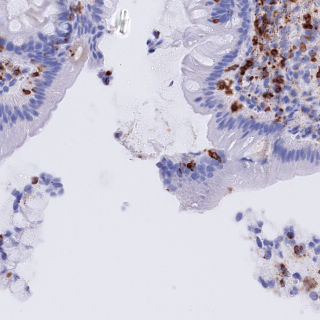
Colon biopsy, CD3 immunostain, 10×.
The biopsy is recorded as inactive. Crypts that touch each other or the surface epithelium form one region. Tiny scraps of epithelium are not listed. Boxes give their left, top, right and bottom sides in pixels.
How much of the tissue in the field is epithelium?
About 55%.
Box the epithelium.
left=0, top=0, right=124, bottom=166
left=157, top=0, right=319, bottom=214